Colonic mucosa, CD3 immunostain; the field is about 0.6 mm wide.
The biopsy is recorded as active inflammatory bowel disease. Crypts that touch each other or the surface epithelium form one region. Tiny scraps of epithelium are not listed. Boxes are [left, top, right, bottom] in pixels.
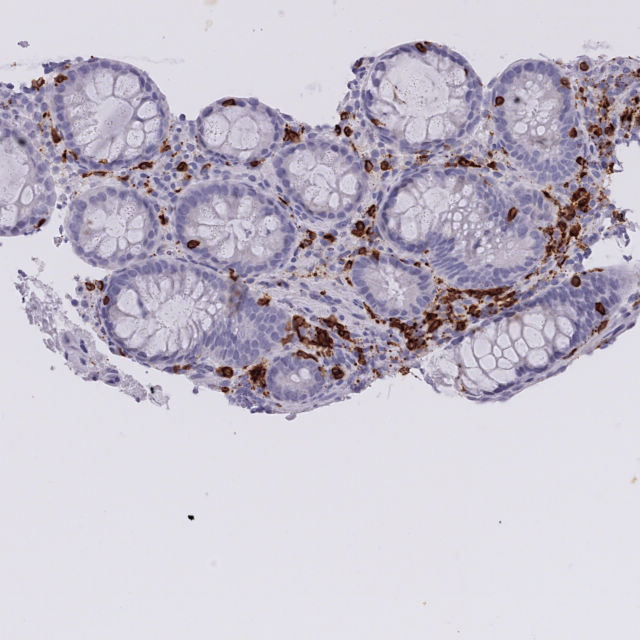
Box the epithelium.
[0, 117, 58, 237]
[51, 58, 170, 173]
[193, 97, 284, 169]
[362, 41, 484, 155]
[490, 58, 587, 187]
[65, 180, 298, 370]
[273, 137, 370, 223]
[349, 253, 435, 318]
[378, 164, 554, 289]
[265, 351, 328, 405]
[420, 266, 639, 401]
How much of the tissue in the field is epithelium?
About 60%.